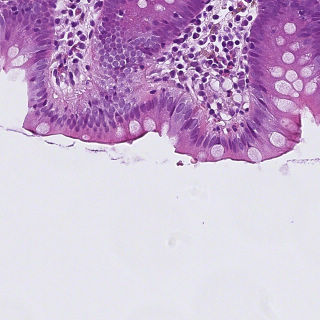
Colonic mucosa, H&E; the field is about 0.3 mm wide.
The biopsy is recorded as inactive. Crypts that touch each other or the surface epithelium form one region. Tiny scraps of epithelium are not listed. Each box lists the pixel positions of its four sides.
Epithelium:
left=0, top=0, right=319, bottom=163
Epithelium makes up about 70% of the tissue, in 1 region, 1 cut by the border.